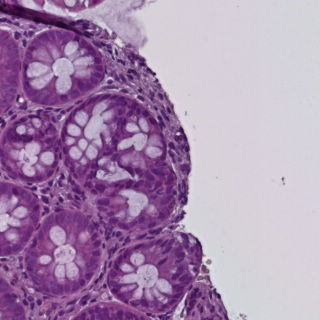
Colon biopsy, H&E, 10×.
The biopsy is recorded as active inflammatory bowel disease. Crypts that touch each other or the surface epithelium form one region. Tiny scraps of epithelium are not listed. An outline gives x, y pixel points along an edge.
Epithelium makes up about 65% of the tissue, in 6 regions, 5 cut by the border.
Epithelium:
9,125 0,139 0,164 9,176 37,184 67,172 95,198 99,214 124,231 152,229 173,212 177,179 164,131 132,98 104,93 62,122 39,112
8,0 13,13 58,28 38,36 23,55 13,37 0,29 0,115 12,106 20,89 33,103 58,107 102,83 106,63 87,40 95,34 92,22 49,14 47,8 78,13 107,0
0,182 0,257 27,246 25,267 37,291 60,298 81,290 95,276 103,257 98,221 85,212 62,210 41,223 36,196
199,239 175,229 128,247 109,271 107,283 112,293 123,302 150,312 174,310 203,262
0,276 0,319 27,319 26,311 19,301 18,295
73,319 149,319 114,302 103,302 91,306